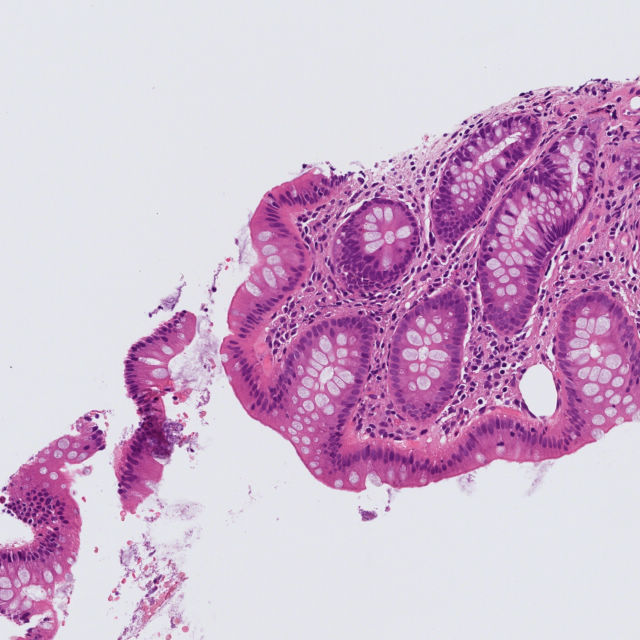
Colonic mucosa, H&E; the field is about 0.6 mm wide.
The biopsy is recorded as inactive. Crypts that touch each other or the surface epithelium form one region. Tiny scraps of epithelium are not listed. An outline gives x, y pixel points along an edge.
Epithelium makes up about 60% of the tissue, in 8 regions, 3 cut by the border.
Epithelium:
534,115 497,117 471,134 449,158 430,204 432,229 442,243 454,244 483,217 505,180 534,151 543,130
597,118 553,141 501,197 483,234 477,277 484,312 504,335 525,326 547,265 591,204 603,125
262,199 249,225 257,262 229,308 221,366 246,412 286,439 325,485 360,492 376,478 397,489 421,488 495,460 553,460 639,416 637,329 617,300 591,292 558,313 560,409 550,420 503,409 475,421 453,445 432,450 358,442 353,414 378,334 371,319 343,312 302,331 276,362 262,351 265,329 311,264 295,216 329,200 348,175 312,168
403,202 384,197 365,202 336,233 333,268 347,291 362,295 400,279 413,263 421,229
637,146 619,148 611,161 612,172 621,181 628,182 639,177 639,147
188,311 177,312 138,341 124,362 125,386 140,418 138,428 115,461 118,496 128,511 161,481 176,439 164,409 164,396 172,376 170,361 192,342 198,321
454,289 414,307 392,338 389,390 399,411 417,429 433,424 461,376 470,318 464,297
89,414 76,422 75,435 53,442 6,488 8,511 33,534 29,543 0,549 0,614 20,625 39,617 18,639 53,639 59,626 55,587 75,562 82,527 67,467 92,457 106,442